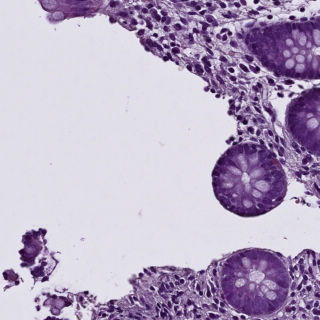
Colonic mucosa, H&E; the field is about 0.3 mm wide.
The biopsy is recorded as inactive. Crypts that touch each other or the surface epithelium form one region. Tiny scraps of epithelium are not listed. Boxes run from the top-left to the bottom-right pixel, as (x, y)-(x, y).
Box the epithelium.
(38, 0)-(104, 23)
(244, 17)-(319, 81)
(286, 88)-(319, 157)
(19, 228)-(56, 282)
(212, 143)-(288, 218)
(220, 248)-(291, 317)
(43, 293)-(72, 319)
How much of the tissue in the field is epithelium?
About 35%.